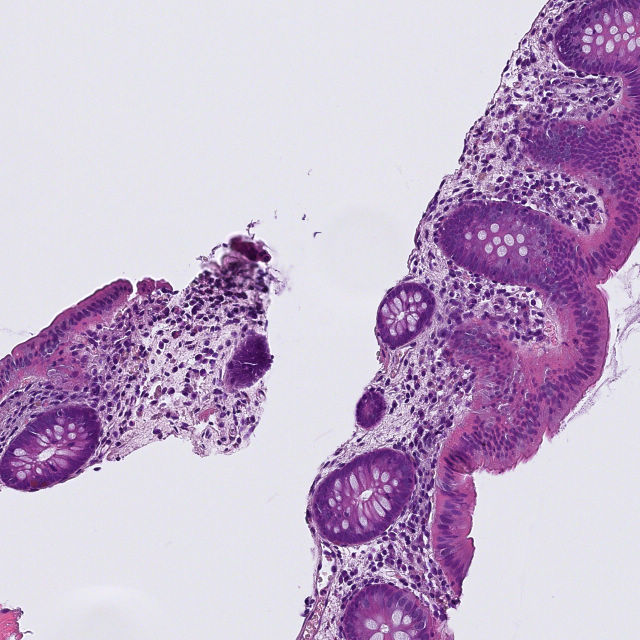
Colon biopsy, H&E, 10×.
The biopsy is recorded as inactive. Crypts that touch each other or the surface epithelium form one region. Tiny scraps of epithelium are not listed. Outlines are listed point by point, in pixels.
Epithelium:
639,0 593,3 554,36 566,66 620,79 621,101 595,121 553,120 521,139 535,163 598,194 604,227 582,237 514,202 476,201 456,209 439,231 443,254 457,265 534,290 562,334 561,345 543,354 519,351 485,321 466,323 451,337 453,353 476,376 470,408 440,455 434,556 457,592 475,552 473,473 500,473 529,459 604,369 611,321 603,285 639,240
230,242 230,246 233,249 251,259 261,260 265,262 270,258 268,252 262,247 248,242 242,242 237,238 233,239
172,286 163,279 146,278 135,285 119,279 59,314 48,327 19,343 0,361 0,401 28,377 66,369 70,362 68,349 86,330 108,321 132,293 149,296 171,291
259,335 247,338 235,351 227,365 226,381 235,389 244,389 255,383 264,375 271,364 272,359 267,342
417,282 404,282 391,289 376,314 376,333 391,348 409,343 431,325 437,303 428,288
96,412 66,405 39,415 6,449 0,462 3,482 32,493 68,480 99,444 102,426
409,458 394,450 375,449 332,472 312,503 321,535 345,547 381,535 410,499 416,474
373,391 366,393 355,409 355,417 358,423 367,429 376,426 386,412 385,399
342,618 346,639 442,639 428,609 413,594 383,583 360,591
Epithelium makes up about 45% of the tissue, in 9 regions, 4 cut by the border.